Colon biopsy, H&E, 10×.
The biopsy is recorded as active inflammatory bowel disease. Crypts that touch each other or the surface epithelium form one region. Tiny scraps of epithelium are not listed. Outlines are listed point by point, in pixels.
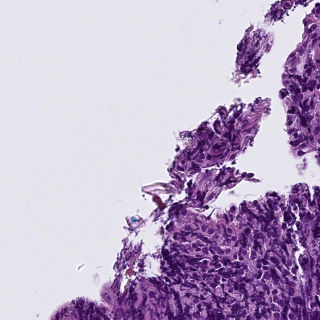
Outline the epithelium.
There is no epithelium in this field.